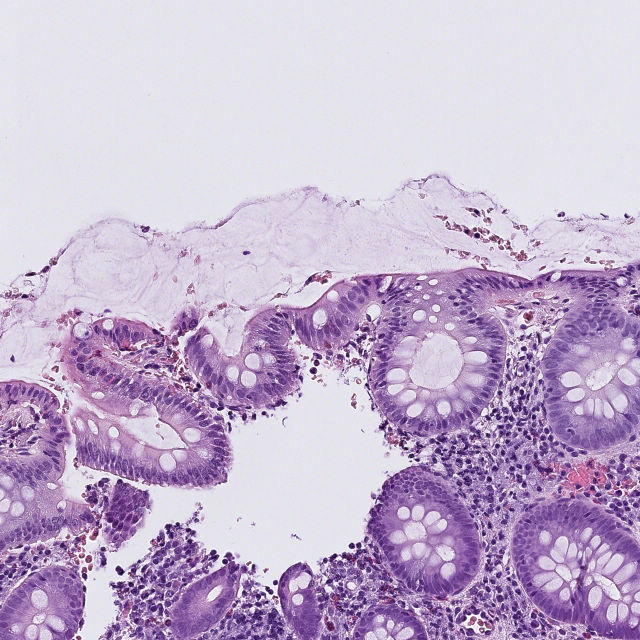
Colon biopsy, H&E, 10×.
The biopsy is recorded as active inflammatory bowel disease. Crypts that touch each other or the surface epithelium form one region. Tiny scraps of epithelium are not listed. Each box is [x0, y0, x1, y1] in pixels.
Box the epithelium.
[0, 316, 233, 554]
[171, 261, 639, 452]
[368, 467, 482, 600]
[511, 499, 639, 639]
[0, 566, 86, 639]
[172, 565, 240, 637]
[278, 563, 322, 639]
[352, 605, 428, 639]
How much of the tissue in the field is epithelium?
About 45%.